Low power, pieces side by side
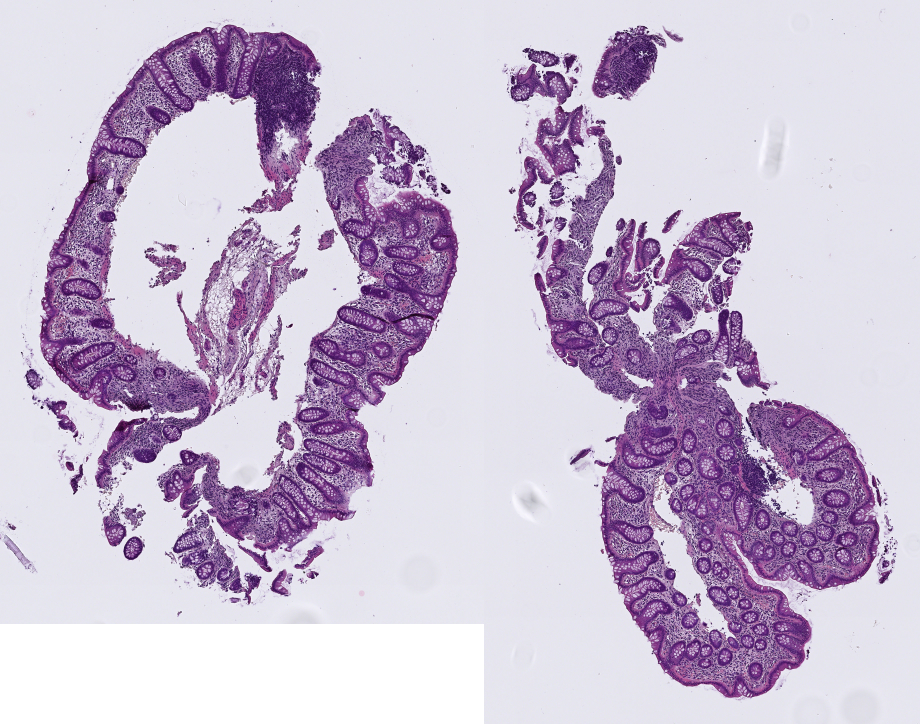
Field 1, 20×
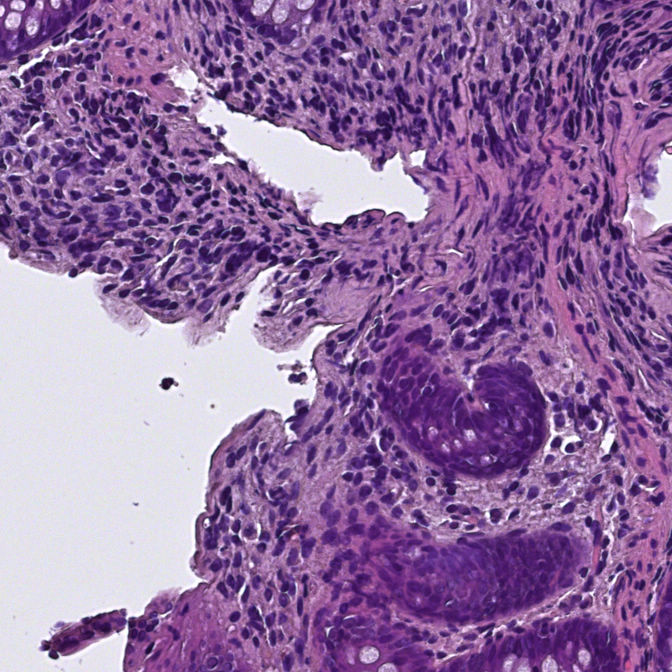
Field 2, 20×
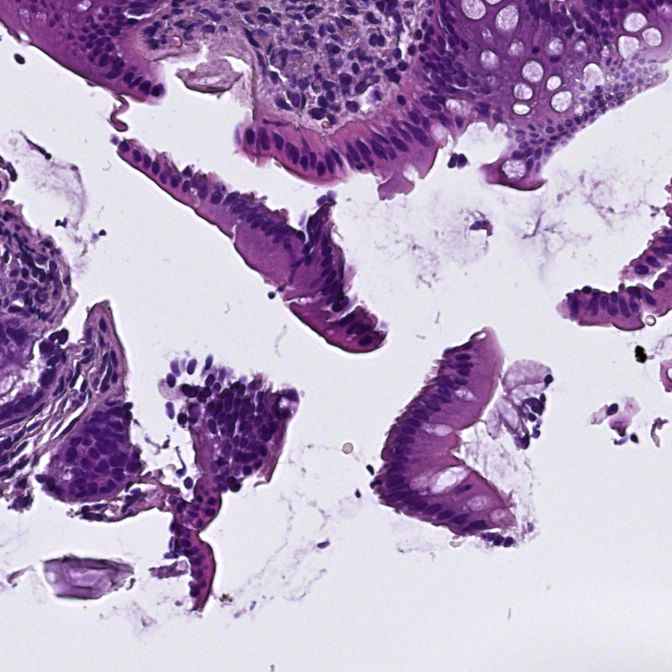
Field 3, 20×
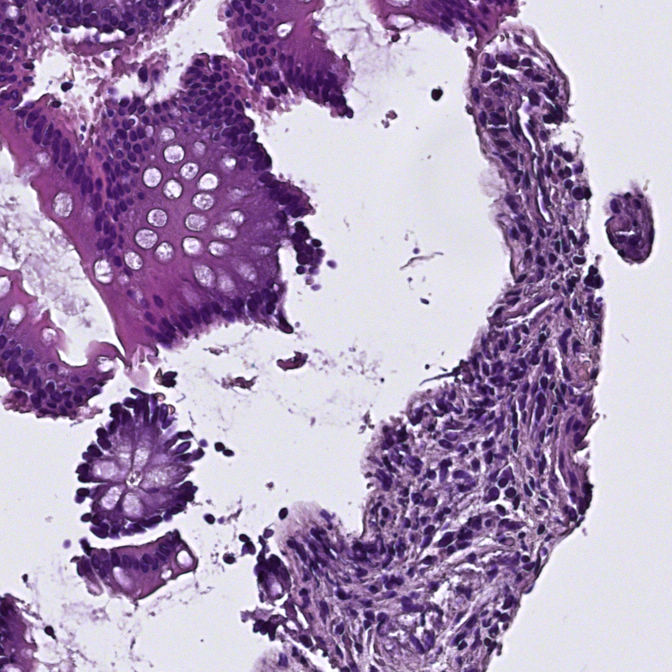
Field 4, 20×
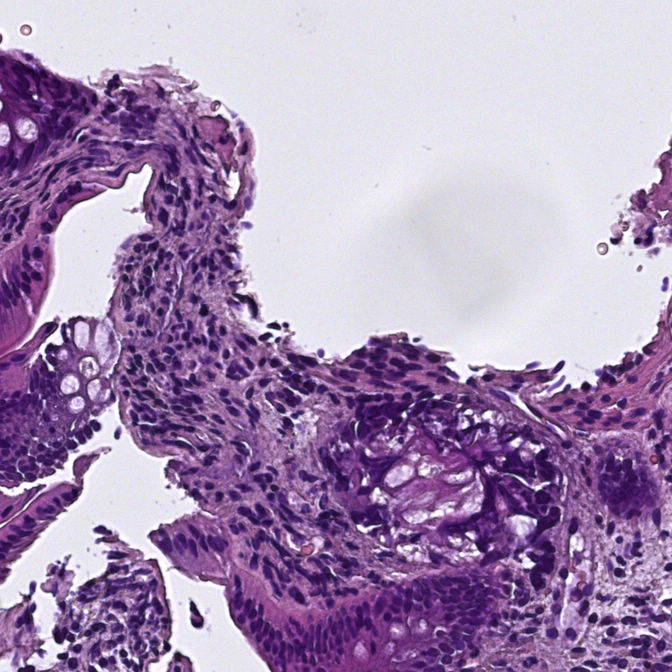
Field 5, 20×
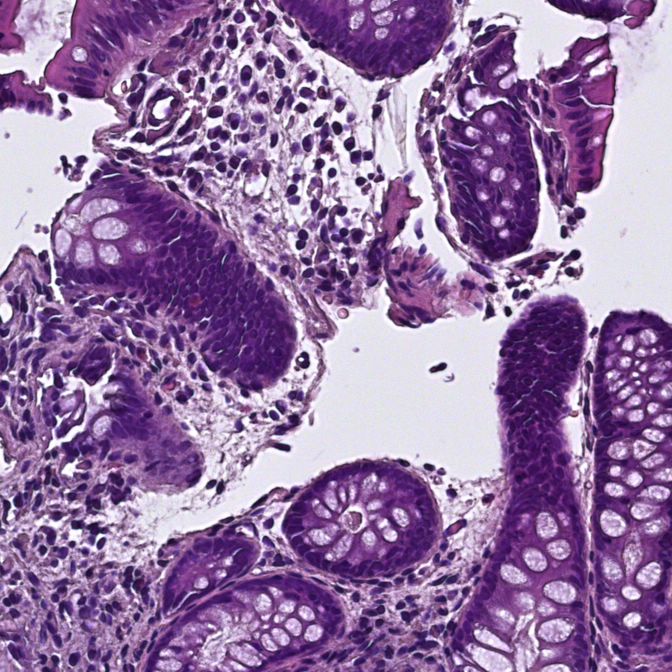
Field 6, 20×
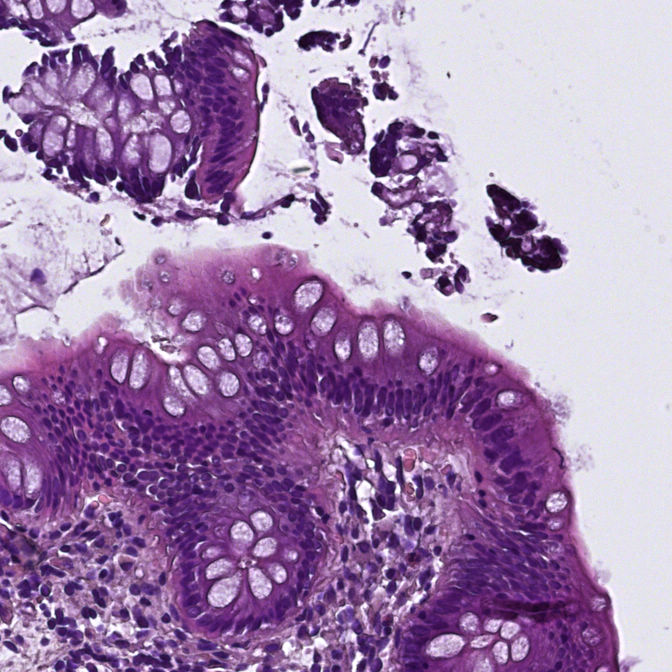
Colon biopsy, hematoxylin and eosin, low and high power.
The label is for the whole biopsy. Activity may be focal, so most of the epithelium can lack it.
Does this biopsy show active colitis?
Inactive: the epithelium is free of neutrophils.